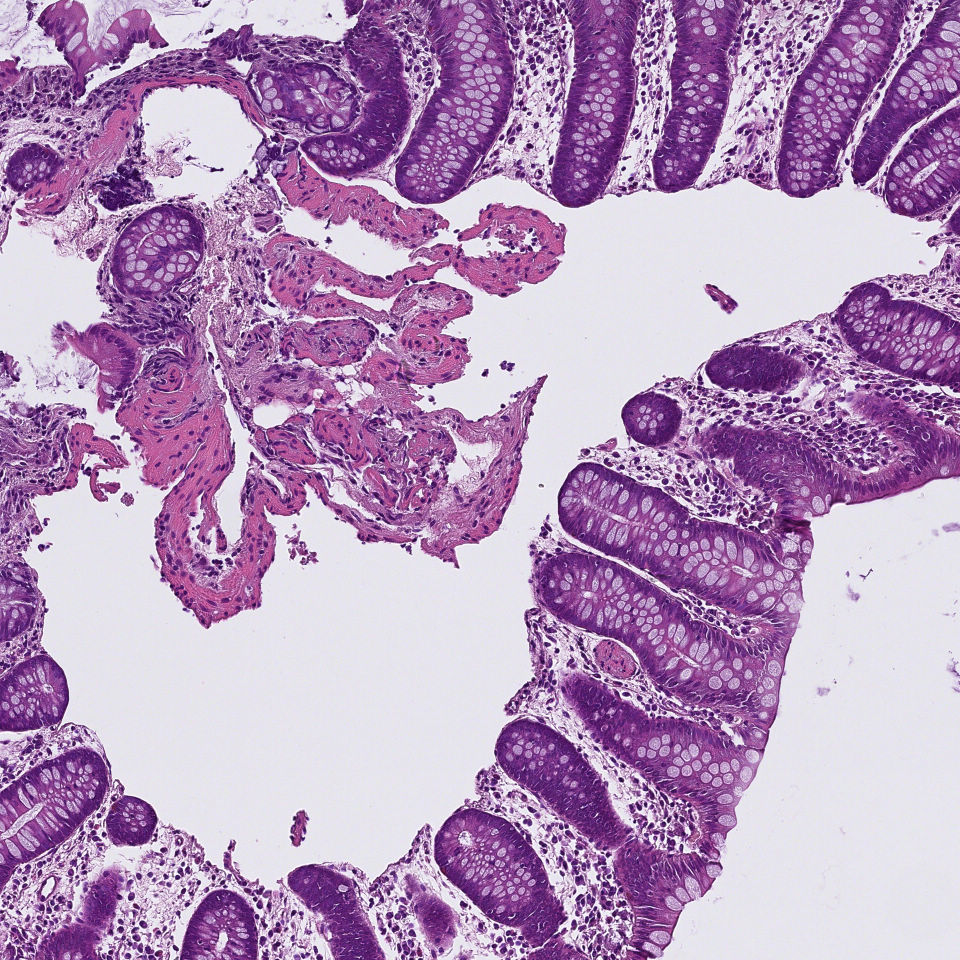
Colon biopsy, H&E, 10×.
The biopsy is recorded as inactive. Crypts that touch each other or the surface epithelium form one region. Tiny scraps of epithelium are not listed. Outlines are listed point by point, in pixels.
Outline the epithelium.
(14, 60) (7, 59) (0, 61) (0, 88) (7, 89) (15, 85) (19, 80) (21, 72) (17, 62)
(37, 21) (71, 67) (72, 92) (77, 97) (85, 94) (91, 73) (103, 66) (123, 62) (136, 44) (147, 43) (153, 49) (168, 45) (150, 15) (141, 9) (120, 15) (95, 42) (91, 40) (87, 11) (74, 0) (60, 0) (49, 5)
(255, 76) (249, 88) (258, 112) (310, 132) (301, 147) (323, 172) (358, 177) (384, 163) (407, 131) (409, 87) (387, 20) (415, 14) (426, 24) (440, 85) (398, 160) (395, 183) (413, 203) (440, 204) (462, 189) (510, 113) (517, 78) (506, 0) (344, 0) (356, 18) (345, 47) (369, 94) (363, 110) (355, 86) (317, 61) (278, 63)
(641, 0) (564, 0) (574, 31) (575, 74) (551, 190) (567, 207) (595, 201) (618, 164) (637, 94) (633, 50)
(745, 0) (672, 0) (677, 43) (671, 110) (652, 159) (654, 180) (665, 193) (690, 187) (716, 145) (730, 102) (729, 49)
(911, 0) (844, 0) (788, 100) (777, 180) (791, 197) (826, 186) (891, 63)
(959, 0) (942, 0) (854, 154) (856, 182) (871, 180) (912, 125) (959, 96)
(959, 106) (924, 126) (890, 165) (884, 198) (893, 212) (910, 218) (931, 214) (959, 192)
(62, 155) (35, 143) (21, 148) (8, 162) (6, 180) (17, 194) (26, 194) (61, 174) (66, 166)
(182, 207) (151, 208) (119, 237) (111, 272) (129, 296) (145, 301) (166, 294) (176, 297) (196, 274) (206, 252) (206, 235) (199, 220)
(0, 350) (0, 395) (3, 390) (17, 386) (22, 372) (14, 357)
(98, 323) (77, 333) (71, 343) (96, 366) (98, 407) (107, 411) (124, 396) (137, 372) (140, 356) (130, 339) (111, 326)
(706, 366) (710, 380) (723, 389) (756, 393) (788, 390) (804, 373) (803, 366) (793, 357) (760, 346) (723, 349)
(838, 308) (840, 331) (862, 359) (899, 376) (959, 392) (959, 323) (913, 300) (895, 299) (870, 282) (857, 286)
(959, 435) (900, 402) (854, 394) (852, 410) (877, 425) (897, 450) (889, 466) (863, 474) (823, 457) (794, 435) (713, 427) (701, 440) (707, 454) (731, 461) (747, 485) (775, 501) (767, 534) (696, 519) (659, 488) (594, 462) (581, 463) (567, 476) (558, 494) (558, 517) (572, 537) (670, 587) (754, 618) (759, 627) (752, 639) (735, 639) (694, 619) (628, 568) (596, 555) (564, 553) (537, 575) (540, 602) (559, 620) (629, 647) (664, 693) (727, 709) (738, 719) (728, 735) (684, 719) (649, 717) (582, 674) (561, 685) (594, 740) (657, 789) (693, 805) (701, 836) (691, 852) (679, 854) (648, 847) (634, 836) (599, 774) (560, 733) (519, 719) (497, 741) (497, 760) (510, 778) (599, 848) (615, 852) (615, 870) (634, 913) (632, 937) (620, 959) (661, 956) (694, 893) (705, 894) (720, 875) (722, 847) (736, 824) (738, 791) (754, 780) (779, 710) (801, 614) (788, 597) (803, 598) (802, 575) (815, 543) (812, 519) (838, 503) (864, 504) (959, 478)
(640, 393) (622, 410) (626, 431) (637, 442) (650, 447) (659, 447) (670, 442) (677, 434) (682, 420) (677, 404) (663, 394)
(22, 562) (12, 562) (0, 568) (0, 644) (27, 631) (38, 611) (40, 593) (36, 579)
(97, 753) (81, 747) (45, 760) (0, 793) (0, 894) (20, 865) (69, 839) (101, 805) (110, 781)
(50, 656) (28, 659) (0, 679) (0, 732) (44, 729) (63, 719) (70, 690) (64, 671)
(113, 869) (90, 885) (78, 921) (44, 941) (35, 959) (98, 959) (97, 945) (115, 916) (123, 886)
(128, 795) (113, 806) (107, 818) (107, 829) (115, 842) (140, 846) (152, 837) (158, 818) (149, 803)
(211, 893) (189, 921) (180, 959) (258, 959) (258, 930) (250, 905) (234, 891)
(289, 876) (292, 891) (323, 918) (323, 934) (335, 959) (385, 959) (347, 877) (316, 864) (299, 867)
(412, 880) (408, 884) (408, 894) (428, 940) (443, 952) (452, 945) (456, 936) (455, 916) (449, 906)
(455, 812) (434, 839) (434, 857) (443, 874) (486, 916) (517, 928) (534, 949) (529, 959) (588, 959) (558, 936) (566, 918) (563, 907) (551, 892) (542, 861) (510, 822) (486, 811)
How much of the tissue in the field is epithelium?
About 40%.